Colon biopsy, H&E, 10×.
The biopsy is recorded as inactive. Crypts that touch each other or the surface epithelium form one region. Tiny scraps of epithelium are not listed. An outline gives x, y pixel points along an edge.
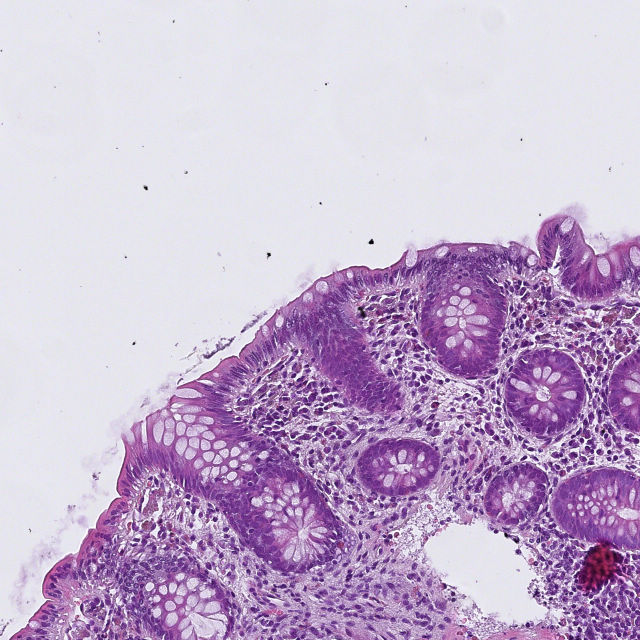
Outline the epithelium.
639,238 596,252 577,222 559,214 541,226 535,250 518,242 442,242 388,267 352,266 316,281 237,355 181,384 187,395 174,395 123,438 118,495 79,551 47,574 44,602 10,639 60,639 79,594 104,582 118,589 152,639 230,639 235,608 220,583 191,559 127,556 120,529 147,482 163,475 212,502 241,542 275,570 301,575 336,558 343,527 313,479 235,412 235,399 257,373 291,349 303,349 353,405 393,414 405,397 365,340 357,320 364,297 416,283 423,338 447,372 471,380 485,375 499,356 509,305 504,278 556,267 564,288 589,303 625,288 639,292; excluding 190,616 199,615 210,621 218,621 225,627 225,629 223,631 217,629 209,637 199,636
540,348 518,360 507,380 505,403 521,428 536,436 553,436 576,421 585,400 585,382 571,357
639,349 615,369 609,390 609,406 616,420 626,430 639,434
357,463 359,478 366,488 394,498 432,484 442,465 438,452 427,444 395,438 371,445
542,470 524,463 500,473 484,497 484,507 491,520 513,527 534,517 547,495 548,478
559,487 552,509 566,531 610,548 639,551 638,475 601,468 577,474
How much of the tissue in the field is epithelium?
About 45%.